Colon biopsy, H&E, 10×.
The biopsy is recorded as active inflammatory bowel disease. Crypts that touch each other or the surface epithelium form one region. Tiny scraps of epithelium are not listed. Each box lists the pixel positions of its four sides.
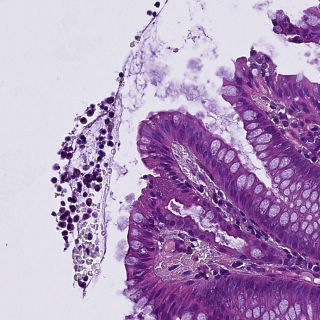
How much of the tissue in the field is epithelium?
About 55%.
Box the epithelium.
left=123, top=53, right=319, bottom=319
left=271, top=0, right=319, bottom=49